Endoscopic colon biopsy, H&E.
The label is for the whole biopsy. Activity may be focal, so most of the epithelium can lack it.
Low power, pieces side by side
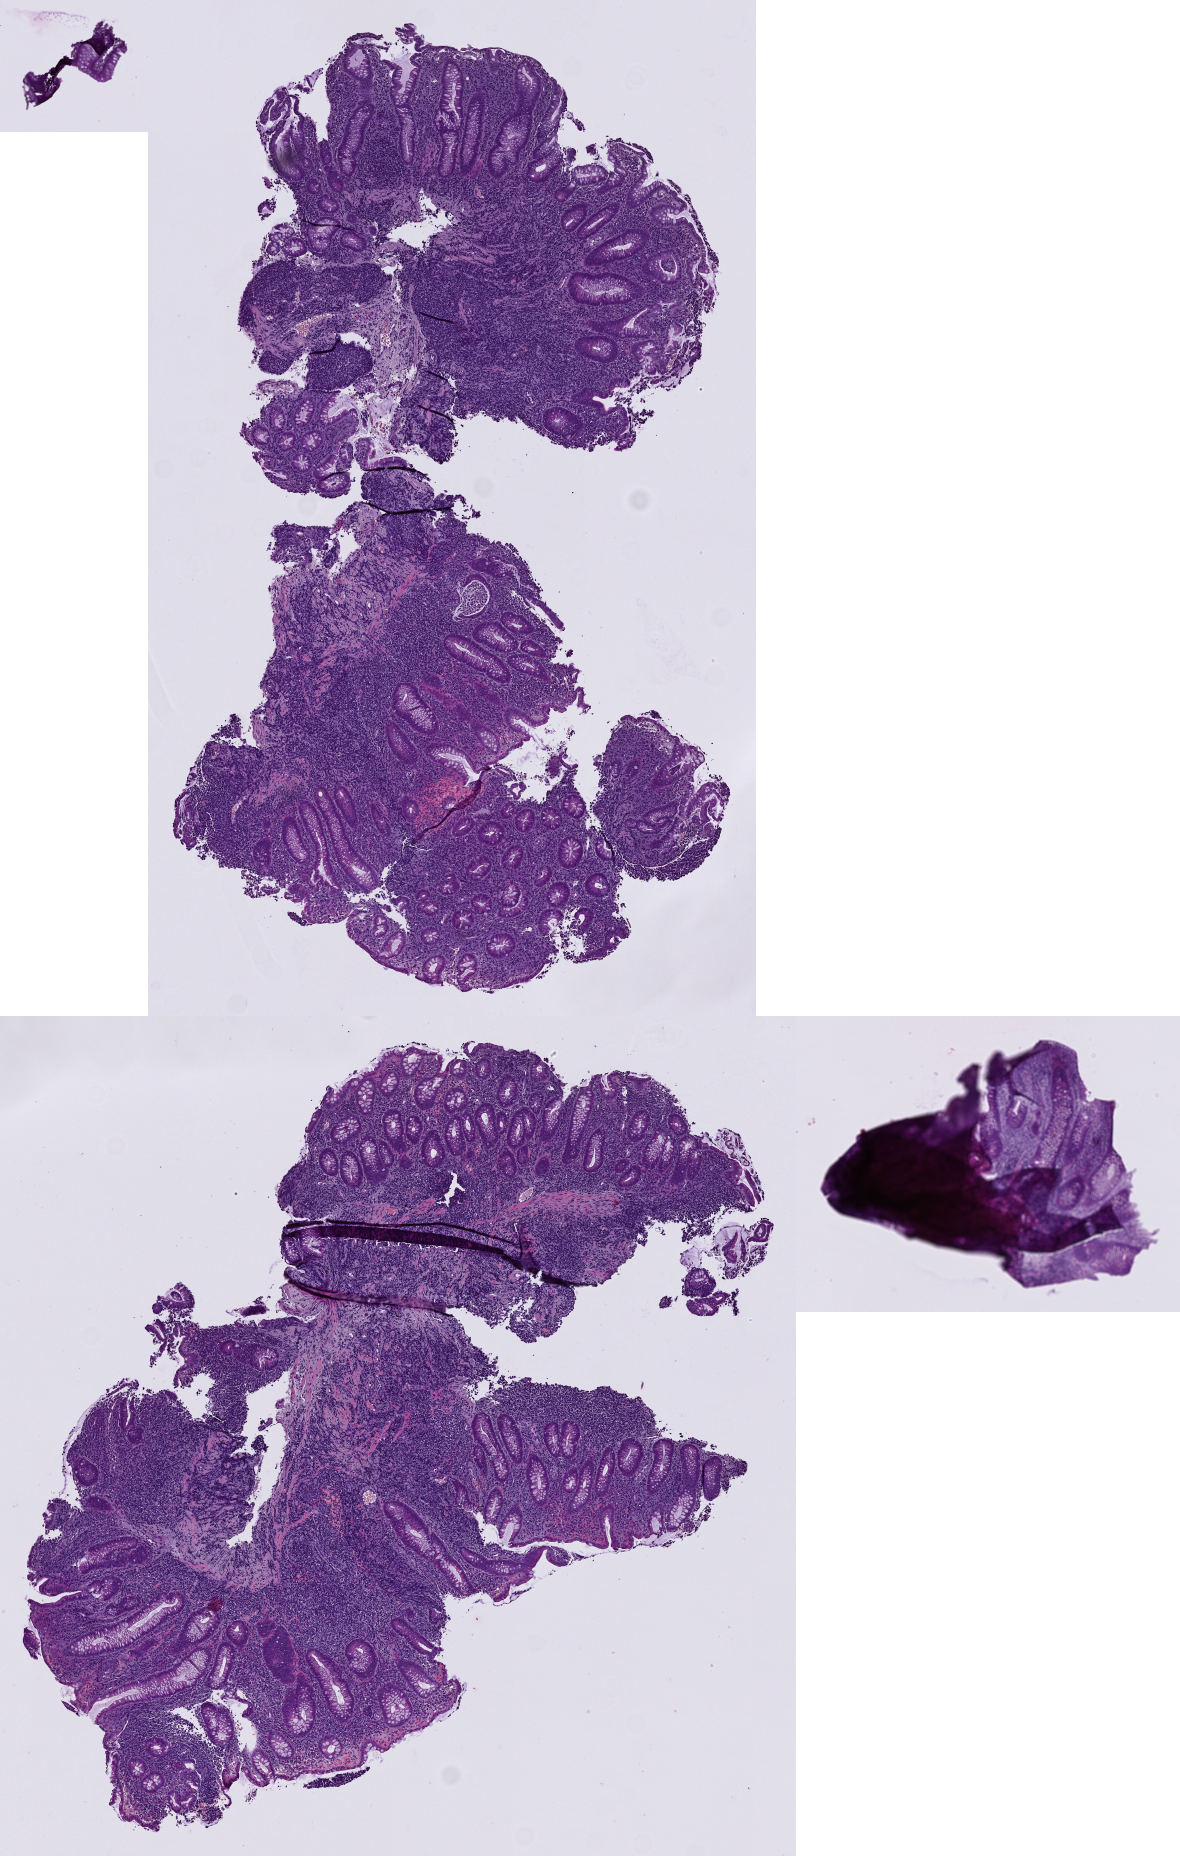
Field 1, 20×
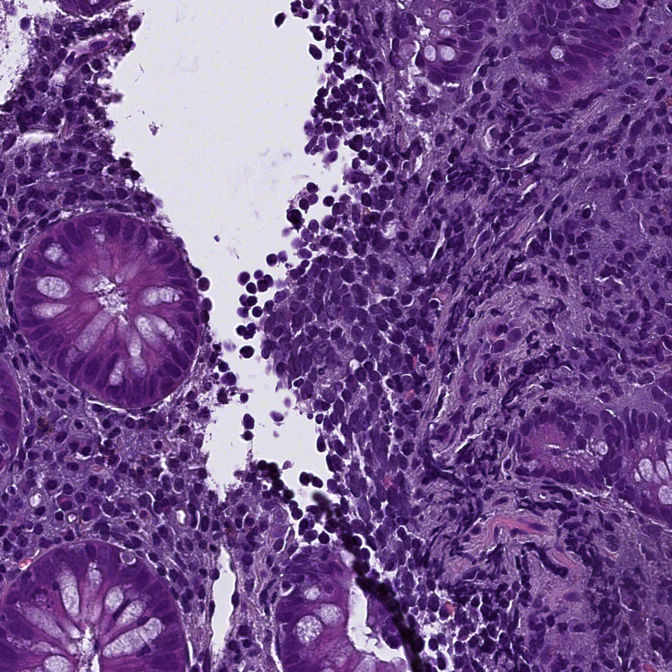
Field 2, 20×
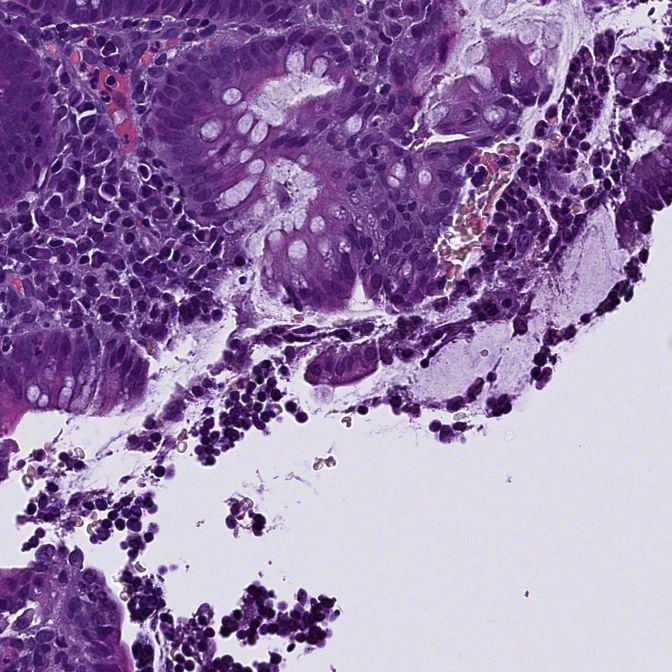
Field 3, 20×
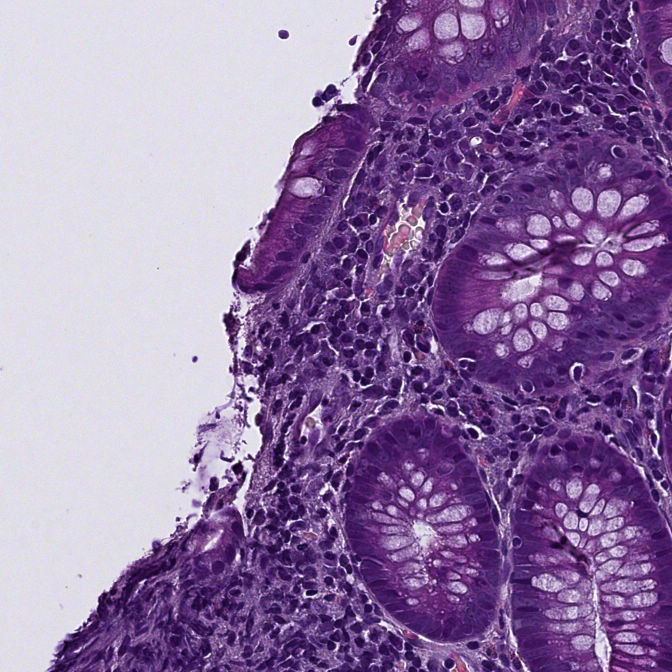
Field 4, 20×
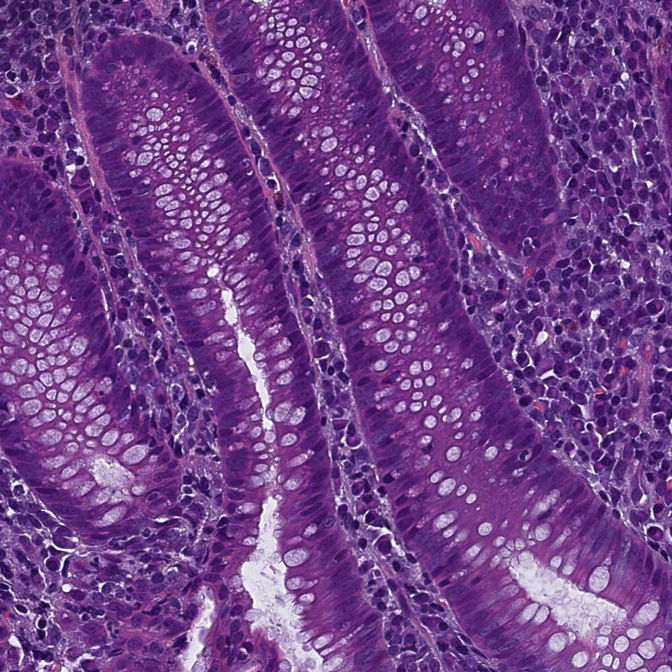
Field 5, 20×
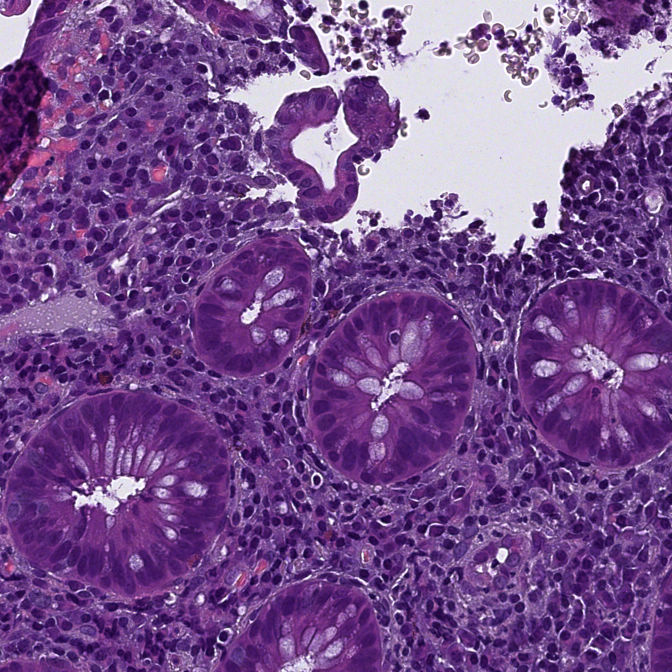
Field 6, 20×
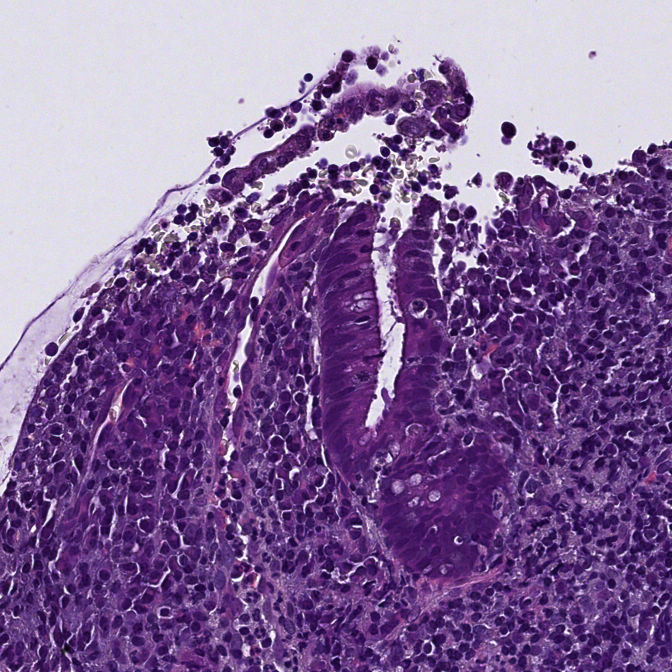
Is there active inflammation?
Colonic mucosa with active inflammation (intraepithelial neutrophils), in inflammatory bowel disease.